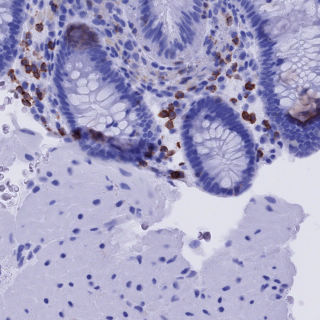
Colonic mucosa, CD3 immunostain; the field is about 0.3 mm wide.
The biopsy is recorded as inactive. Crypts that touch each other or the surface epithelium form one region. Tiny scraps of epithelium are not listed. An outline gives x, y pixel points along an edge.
Epithelium:
25,0 0,0 0,77 17,59
70,26 57,53 53,83 72,136 99,161 144,163 161,134 153,113 115,67 98,35 82,23
132,0 141,36 161,61 184,60 197,48 206,27 208,0
204,97 183,115 183,152 199,188 221,198 236,197 250,188 256,175 254,139 227,102
232,0 244,13 257,40 260,92 267,115 279,127 294,157 316,153 319,0
Epithelium makes up about 30% of the tissue, in 5 regions, 3 cut by the border.